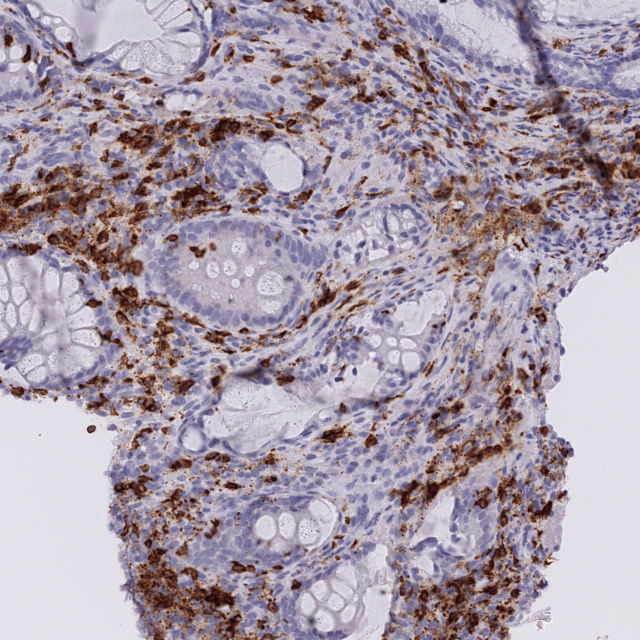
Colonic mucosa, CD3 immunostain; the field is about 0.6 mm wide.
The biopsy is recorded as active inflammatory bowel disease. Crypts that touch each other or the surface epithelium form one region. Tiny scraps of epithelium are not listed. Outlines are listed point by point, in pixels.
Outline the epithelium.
(3, 0) (26, 24) (0, 12) (0, 106) (33, 107) (65, 86) (64, 70) (27, 25) (84, 71) (79, 79) (86, 93) (132, 116) (187, 117) (198, 110) (264, 114) (287, 104) (271, 89) (192, 86) (211, 54) (211, 33) (195, 0) (135, 0) (157, 35) (121, 39) (98, 49) (102, 7) (112, 0) (72, 0) (72, 24) (38, 0)
(378, 0) (410, 29) (479, 70) (544, 91) (639, 102) (639, 47) (603, 59) (563, 50) (578, 31) (637, 21) (632, 9) (607, 18) (593, 14) (621, 0)
(0, 247) (3, 370) (35, 393) (64, 393) (112, 365) (125, 338) (85, 267) (50, 247)
(429, 224) (404, 199) (367, 207) (318, 241) (246, 217) (189, 220) (156, 241) (146, 258) (157, 287) (181, 308) (223, 329) (266, 330) (292, 314) (305, 280) (330, 261) (358, 269) (383, 265) (414, 249)
(203, 164) (216, 189) (245, 187) (279, 196) (304, 191) (314, 176) (310, 161) (285, 139) (230, 142); excluding (266, 155) (272, 150) (281, 150) (301, 167) (301, 173) (296, 180) (274, 180) (269, 174) (264, 172)
(449, 288) (431, 284) (386, 298) (368, 323) (295, 370) (255, 365) (229, 372) (199, 412) (182, 421) (174, 453) (196, 459) (221, 450) (252, 460) (392, 403) (426, 373) (443, 343) (454, 304)
(339, 507) (332, 495) (317, 491) (270, 494) (183, 546) (179, 558) (212, 570) (287, 568) (329, 542)
(484, 487) (466, 486) (454, 498) (444, 538) (431, 536) (412, 548) (410, 572) (417, 583) (436, 582) (489, 550) (494, 541) (495, 508)
(383, 529) (372, 529) (317, 573) (291, 584) (277, 604) (287, 634) (295, 639) (349, 639) (368, 624) (365, 600) (380, 579) (371, 565) (372, 556) (381, 547) (393, 547)
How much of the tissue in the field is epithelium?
About 35%.